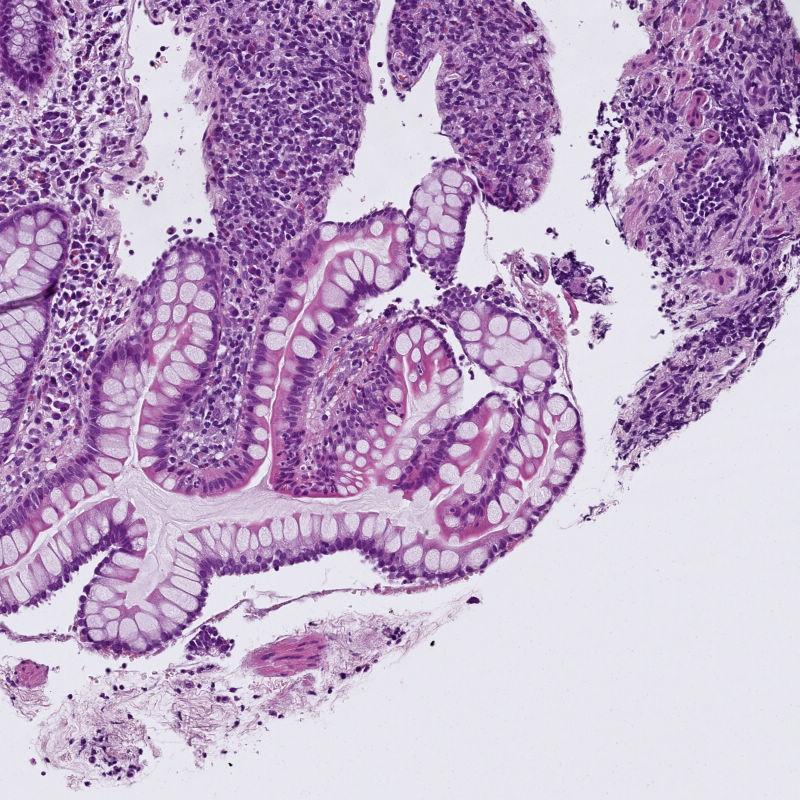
Colon biopsy, H&E, 10×.
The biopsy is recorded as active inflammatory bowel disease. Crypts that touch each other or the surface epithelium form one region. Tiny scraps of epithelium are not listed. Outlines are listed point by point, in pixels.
Epithelium makes up about 35% of the tissue, in 4 regions, 3 cut by the border.
Epithelium:
0,0 1,70 22,93 40,93 56,66 54,0
56,204 23,208 0,223 0,321 9,317 26,337 0,364 0,469 26,409 69,254 70,225
464,163 455,158 438,163 406,210 386,207 352,221 327,220 296,245 257,329 239,437 212,468 183,465 175,449 218,353 222,262 213,247 200,242 166,251 138,290 124,336 97,364 78,448 0,519 0,572 25,558 53,526 47,512 61,520 120,473 102,464 124,465 133,446 155,486 188,498 238,492 269,452 271,486 290,499 349,500 372,484 407,501 422,490 432,502 445,492 434,509 437,538 418,532 407,542 403,526 387,520 380,529 373,511 358,511 354,528 346,512 333,513 330,537 324,515 313,512 308,532 299,529 291,538 284,533 277,538 272,519 245,526 219,523 217,535 211,526 190,532 197,542 190,547 193,554 178,549 173,564 190,573 199,589 179,586 171,571 144,609 127,605 124,588 140,570 120,557 143,560 150,533 131,502 109,498 71,519 46,545 57,570 35,554 24,599 8,576 0,577 0,616 47,601 81,566 106,552 79,598 80,638 100,654 138,658 162,652 201,615 214,576 265,573 357,550 394,578 447,584 484,571 524,541 565,494 587,450 578,408 552,390 561,366 558,348 527,316 464,287 448,290 442,299 463,358 493,380 505,366 501,359 487,360 497,342 538,344 537,354 514,367 512,380 498,381 514,399 492,391 464,413 443,416 441,410 451,409 462,392 463,372 444,331 426,318 410,317 392,328 368,375 343,393 318,435 308,422 327,355 366,302 399,287 414,263 442,288 453,281 479,194
235,640 225,638 213,626 202,626 185,644 184,658 188,663 195,662 199,658 228,658 235,646